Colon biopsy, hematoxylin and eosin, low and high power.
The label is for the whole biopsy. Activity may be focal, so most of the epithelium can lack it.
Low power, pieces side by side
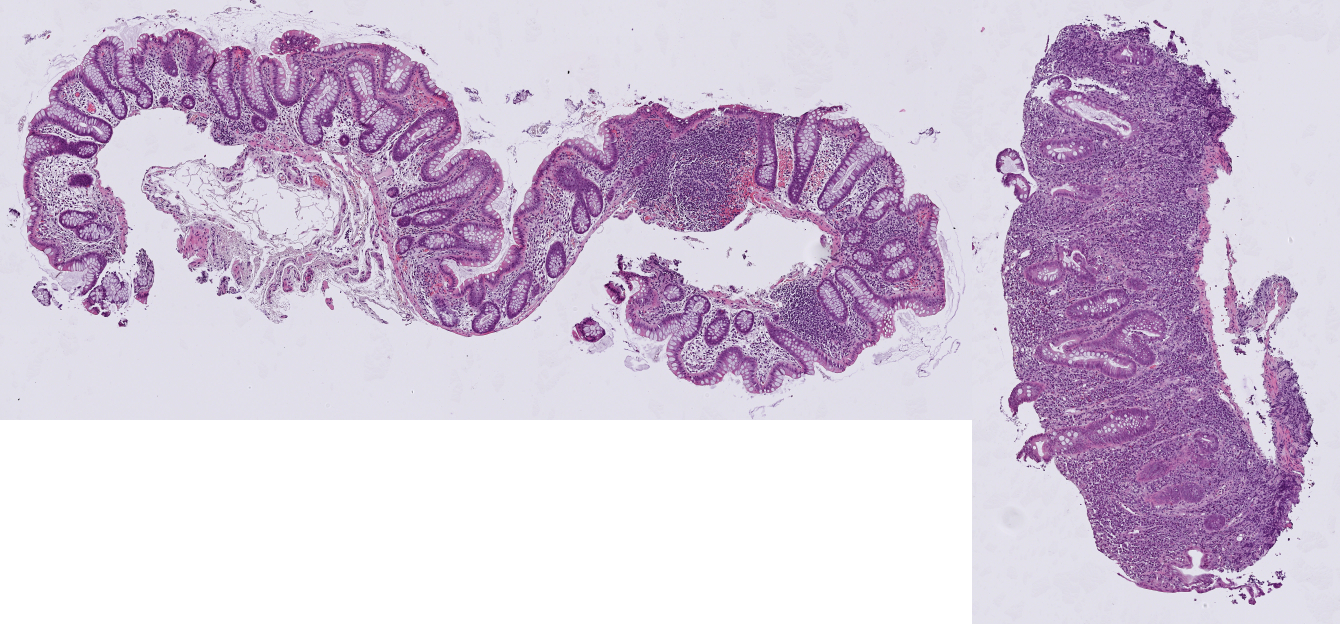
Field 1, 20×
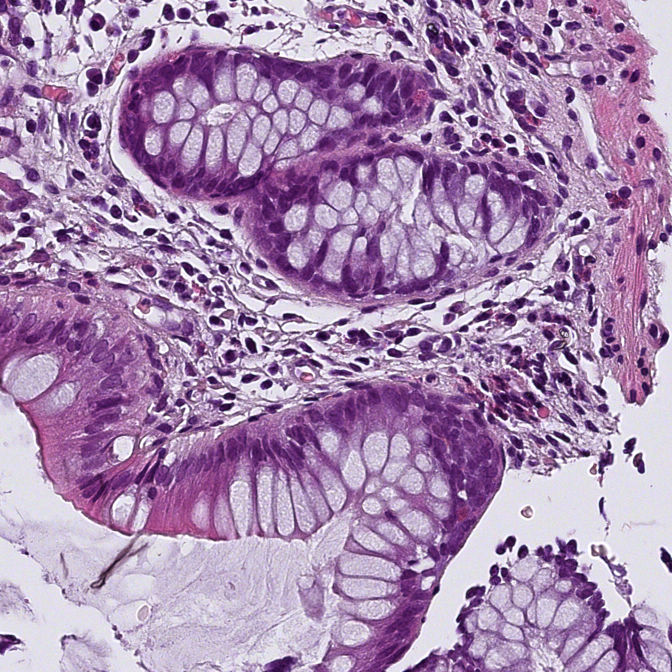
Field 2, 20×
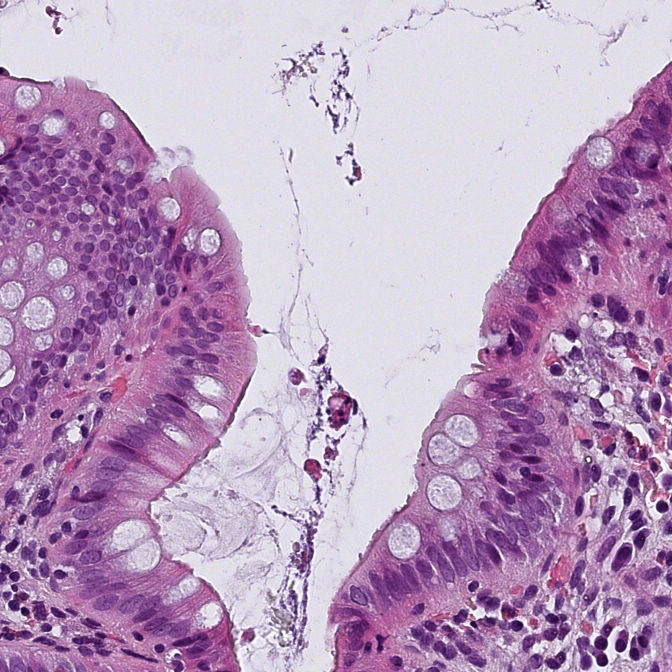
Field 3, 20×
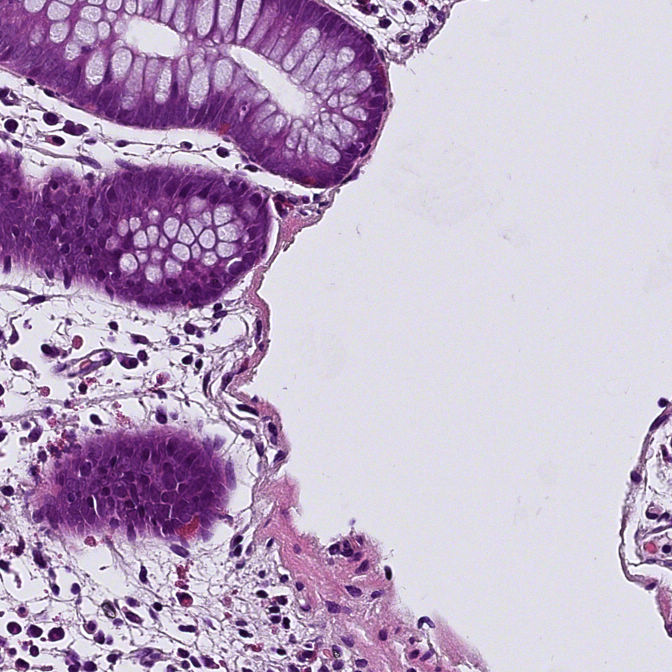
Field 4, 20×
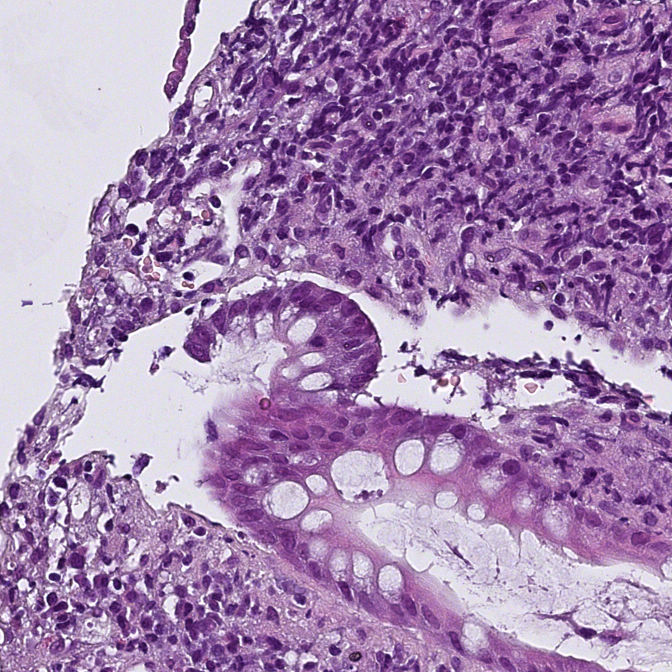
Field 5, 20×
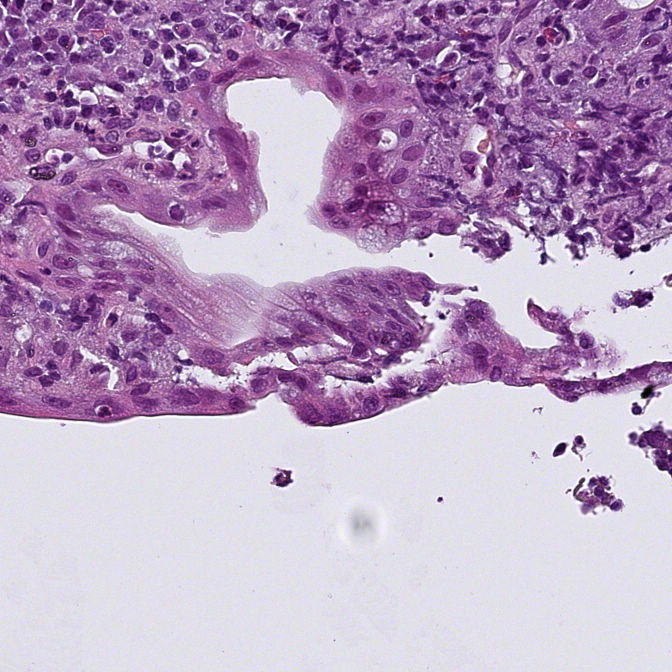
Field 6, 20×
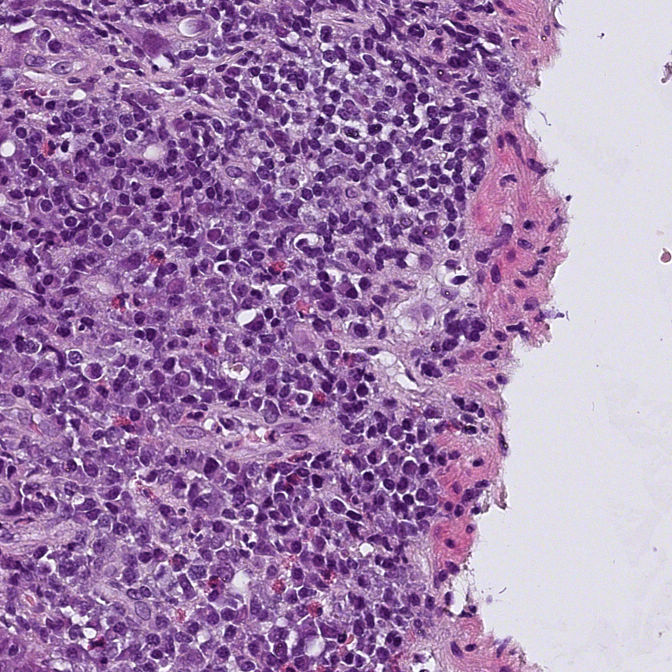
Colonic mucosa with active inflammation (intraepithelial neutrophils), in inflammatory bowel disease.